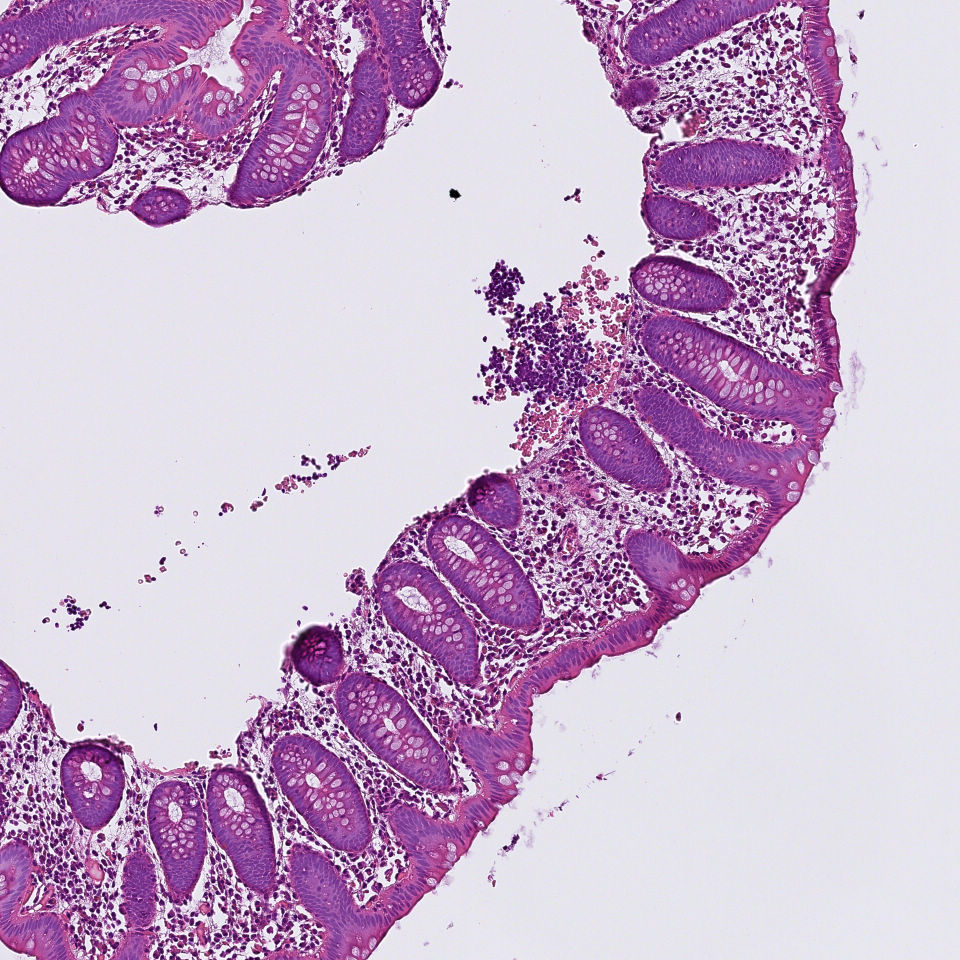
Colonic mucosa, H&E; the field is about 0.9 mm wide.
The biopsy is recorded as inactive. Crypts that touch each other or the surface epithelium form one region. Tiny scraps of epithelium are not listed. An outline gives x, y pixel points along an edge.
Epithelium:
(0, 21) (0, 79) (102, 30) (139, 25) (165, 31) (157, 41) (127, 48) (96, 84) (67, 95) (55, 115) (6, 141) (0, 186) (19, 204) (53, 205) (110, 169) (119, 147) (112, 121) (138, 128) (184, 116) (212, 140) (243, 121) (276, 75) (271, 112) (239, 163) (230, 200) (248, 205) (283, 195) (326, 145) (334, 120) (332, 82) (320, 56) (287, 33) (292, 0) (254, 1) (231, 47) (241, 72) (237, 92) (188, 61) (241, 13) (245, 0) (55, 0)
(830, 0) (679, 0) (635, 27) (625, 46) (633, 60) (654, 67) (781, 4) (799, 7) (805, 20) (803, 61) (816, 95) (815, 119) (823, 122) (820, 153) (837, 197) (833, 244) (812, 285) (808, 315) (817, 348) (815, 369) (808, 374) (795, 372) (732, 336) (678, 316) (653, 317) (641, 336) (653, 362) (718, 406) (795, 428) (791, 443) (771, 446) (708, 427) (693, 409) (656, 387) (648, 386) (636, 396) (641, 416) (703, 472) (751, 490) (762, 500) (760, 509) (747, 528) (721, 551) (708, 556) (688, 556) (650, 530) (630, 534) (625, 548) (632, 569) (646, 588) (648, 601) (591, 640) (563, 644) (528, 669) (505, 697) (496, 729) (472, 726) (459, 731) (458, 747) (477, 775) (476, 792) (452, 817) (437, 818) (406, 804) (392, 812) (390, 827) (404, 849) (408, 867) (373, 903) (358, 905) (322, 854) (307, 846) (296, 849) (289, 858) (292, 888) (322, 929) (322, 943) (312, 953) (283, 951) (267, 959) (368, 959) (391, 928) (436, 889) (478, 834) (518, 795) (519, 781) (533, 760) (534, 699) (559, 681) (576, 678) (603, 656) (613, 658) (652, 643) (663, 626) (693, 606) (702, 589) (749, 562) (783, 518) (783, 512) (800, 501) (813, 468) (821, 462) (824, 440) (836, 418) (834, 403) (843, 383) (832, 288) (848, 267) (858, 236) (854, 159) (843, 133) (846, 115) (839, 104) (843, 82) (837, 38) (829, 18)
(423, 0) (367, 0) (389, 75) (370, 51) (357, 58) (350, 106) (342, 124) (340, 161) (350, 163) (370, 155) (384, 138) (390, 113) (388, 85) (397, 101) (410, 110) (424, 106) (438, 90) (443, 73) (424, 37)
(651, 80) (639, 80) (631, 83) (622, 91) (618, 103) (626, 110) (644, 106) (656, 97) (657, 87)
(131, 206) (137, 218) (159, 228) (184, 218) (188, 214) (190, 201) (177, 189) (156, 186) (141, 194)
(630, 275) (644, 299) (665, 309) (712, 314) (727, 307) (735, 295) (732, 286) (713, 270) (674, 256) (650, 255)
(641, 205) (641, 214) (646, 224) (666, 238) (690, 241) (718, 230) (719, 221) (716, 216) (692, 202) (654, 195)
(656, 175) (666, 185) (683, 190) (743, 190) (780, 179) (798, 160) (778, 145) (717, 138) (667, 152) (660, 158)
(482, 476) (468, 491) (470, 506) (485, 522) (504, 530) (512, 529) (520, 523) (522, 499) (515, 484) (499, 473)
(587, 408) (578, 431) (590, 459) (620, 483) (656, 494) (665, 491) (672, 475) (647, 435) (620, 412) (599, 405)
(313, 626) (296, 641) (291, 660) (296, 670) (314, 685) (332, 684) (338, 679) (345, 663) (342, 640) (324, 626)
(385, 568) (376, 579) (373, 595) (389, 624) (427, 652) (453, 680) (468, 686) (476, 684) (482, 669) (479, 638) (447, 586) (418, 563) (400, 561)
(439, 515) (426, 547) (442, 575) (493, 622) (517, 631) (537, 628) (544, 607) (517, 560) (469, 517)
(0, 659) (0, 735) (11, 728) (23, 702) (23, 691) (17, 675)
(75, 745) (60, 767) (63, 790) (77, 821) (88, 830) (99, 830) (120, 806) (125, 789) (123, 769) (110, 750) (94, 743)
(220, 767) (212, 772) (206, 789) (212, 834) (242, 883) (264, 895) (277, 881) (271, 815) (249, 775) (236, 767)
(282, 738) (272, 752) (281, 790) (326, 842) (348, 853) (363, 850) (372, 839) (373, 826) (360, 787) (347, 767) (313, 737)
(344, 679) (335, 692) (335, 706) (350, 732) (419, 787) (442, 795) (450, 792) (454, 776) (449, 761) (405, 698) (370, 673) (355, 672)
(6, 845) (0, 850) (0, 940) (13, 951) (35, 959) (82, 959) (74, 952) (67, 928) (56, 914) (21, 913) (32, 889) (34, 858) (30, 847) (22, 841)
(142, 851) (133, 854) (123, 869) (119, 909) (127, 934) (121, 948) (110, 959) (150, 959) (151, 931) (158, 912) (158, 880) (152, 860)
(170, 780) (153, 790) (147, 824) (166, 884) (175, 896) (187, 897) (202, 873) (208, 851) (207, 825) (194, 789) (185, 782)
Epithelium makes up about 45% of the tissue, in 21 regions, 6 cut by the border.